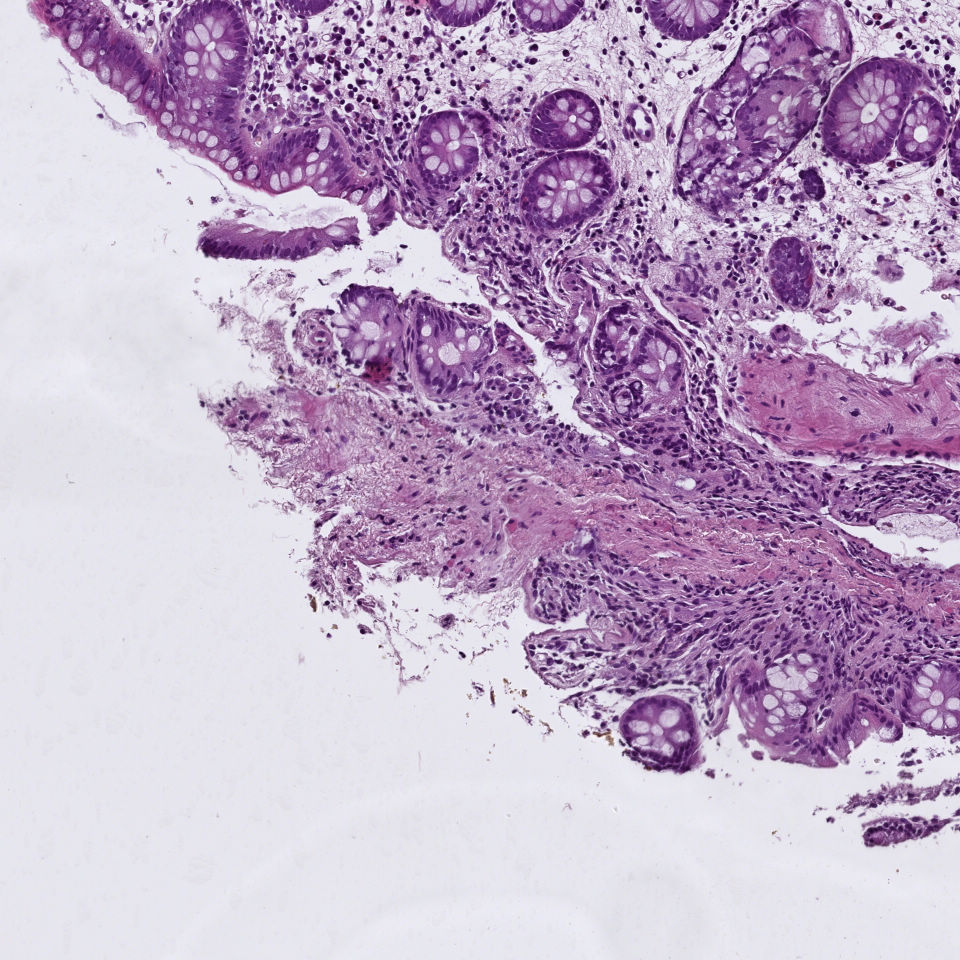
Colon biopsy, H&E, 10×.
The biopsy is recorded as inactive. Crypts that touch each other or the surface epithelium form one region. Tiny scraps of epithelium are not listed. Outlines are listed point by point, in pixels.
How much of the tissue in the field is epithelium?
About 25%.
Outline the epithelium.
34,0 35,14 80,66 120,93 162,138 236,184 272,196 309,187 360,207 372,236 393,223 397,206 388,186 357,171 328,122 261,145 252,141 242,117 250,28 230,1 200,0 185,9 154,61 102,0
278,0 288,11 302,17 317,15 329,8 336,0
474,109 433,114 415,142 408,171 434,211 475,171 480,149 493,141 492,124
427,0 434,14 443,24 459,29 481,21 493,9 497,1
514,8 524,25 539,33 549,33 569,25 585,0 514,0
578,89 551,94 535,109 528,125 536,145 567,150 543,161 523,187 522,225 537,234 558,232 595,217 617,187 602,157 579,150 596,136 602,117 594,100
645,0 654,27 682,42 695,41 717,30 736,0
925,72 873,58 841,80 855,47 846,15 832,0 799,0 753,29 689,106 673,186 712,215 729,213 814,128 831,90 821,134 835,157 869,165 895,146 909,163 932,161 948,123
959,119 948,146 951,170 959,180
361,238 359,221 355,217 343,217 324,227 269,231 246,223 222,221 206,231 200,246 206,255 217,259 294,262 323,250 339,251 356,245
783,237 768,255 770,285 781,302 801,308 809,302 815,285 813,258 800,240
811,166 802,169 798,176 807,197 812,201 816,201 825,195 825,184 818,169
331,314 345,359 366,378 388,383 390,375 410,357 416,378 434,399 450,400 473,389 495,348 518,370 528,371 537,359 524,338 505,322 497,321 492,330 480,320 424,301 402,299 380,286 352,285 339,297 338,309
569,274 562,281 569,293 570,308 561,336 546,343 543,349 568,376 582,380 587,375 587,368 581,352 594,324 597,292 581,276
624,302 597,327 594,356 612,411 638,420 674,398 687,360 676,339
636,702 621,722 627,744 664,769 683,774 695,768 701,757 701,737 690,706 669,695
730,673 724,715 733,706 750,737 791,763 827,769 872,735 889,744 903,737 901,723 864,696 853,697 822,729 813,728 830,667 816,649 792,647 762,663 742,660
915,664 902,679 901,716 910,727 932,736 959,739 959,666 937,658
949,821 936,816 930,820 921,816 915,816 909,819 904,817 882,817 865,823 863,825 865,831 862,837 864,844 868,848 884,848 915,839 926,838 931,834 939,832